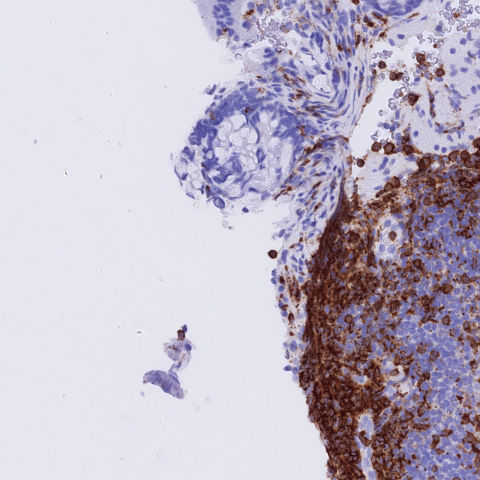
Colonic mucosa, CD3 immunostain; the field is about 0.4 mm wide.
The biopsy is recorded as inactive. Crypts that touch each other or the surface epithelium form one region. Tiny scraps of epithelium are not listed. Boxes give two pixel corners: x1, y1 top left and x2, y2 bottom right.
Epithelium:
x1=191 y1=89 x2=307 y2=201
x1=194 y1=0 x2=247 y2=46
x1=364 y1=0 x2=427 y2=18
Epithelium makes up about 10% of the tissue, in 3 regions, 2 cut by the border.